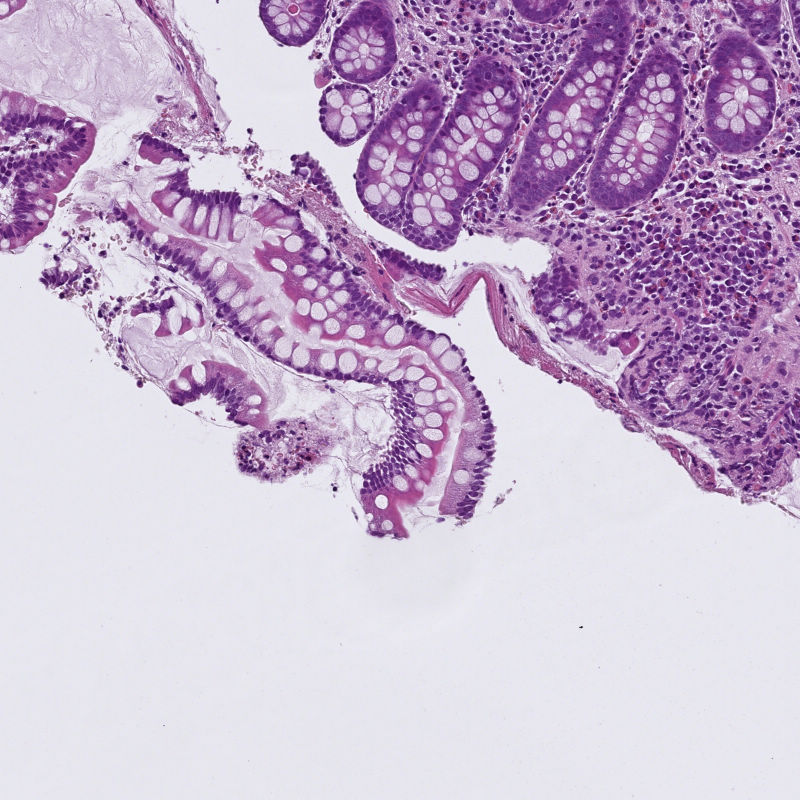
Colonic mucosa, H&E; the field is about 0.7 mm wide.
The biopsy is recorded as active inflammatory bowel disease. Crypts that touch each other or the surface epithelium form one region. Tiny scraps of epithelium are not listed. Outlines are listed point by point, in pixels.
Epithelium:
(0, 89) (0, 141) (24, 130) (55, 134) (55, 144) (48, 150) (0, 160) (0, 185) (13, 196) (8, 213) (0, 210) (0, 252) (26, 246) (46, 230) (55, 214) (57, 194) (68, 187) (92, 155) (98, 132) (83, 117) (22, 92)
(259, 16) (275, 40) (299, 47) (318, 34) (326, 17) (328, 0) (260, 0)
(364, 0) (332, 40) (329, 59) (345, 82) (323, 92) (319, 123) (341, 147) (371, 133) (355, 177) (364, 209) (416, 246) (445, 251) (461, 231) (466, 200) (508, 148) (523, 99) (511, 70) (483, 57) (448, 116) (442, 92) (425, 80) (373, 128) (377, 107) (365, 86) (393, 69) (398, 48) (388, 1)
(628, 0) (608, 0) (594, 14) (570, 69) (530, 129) (509, 182) (515, 209) (527, 214) (538, 208) (591, 152) (632, 41)
(511, 0) (522, 17) (537, 23) (556, 17) (571, 0)
(660, 46) (646, 57) (630, 82) (589, 173) (592, 200) (611, 212) (647, 198) (660, 187) (676, 154) (685, 90) (679, 61)
(732, 32) (712, 56) (704, 121) (714, 145) (739, 155) (757, 146) (771, 129) (777, 90) (761, 51) (744, 35)
(729, 0) (741, 20) (755, 32) (771, 34) (779, 27) (782, 0)
(142, 135) (138, 153) (157, 166) (165, 161) (177, 165) (156, 178) (164, 186) (151, 201) (186, 233) (214, 243) (239, 243) (237, 228) (244, 219) (274, 232) (274, 242) (263, 238) (256, 243) (256, 259) (281, 278) (280, 287) (292, 303) (293, 328) (306, 336) (316, 329) (326, 344) (307, 346) (304, 363) (296, 358) (302, 345) (296, 340) (289, 353) (281, 355) (279, 343) (287, 338) (283, 318) (262, 309) (265, 299) (255, 293) (247, 275) (219, 254) (208, 261) (209, 247) (178, 237) (132, 202) (114, 198) (108, 215) (126, 228) (130, 239) (198, 286) (232, 329) (272, 361) (303, 375) (389, 390) (394, 432) (378, 462) (363, 474) (359, 490) (368, 531) (376, 537) (403, 532) (403, 512) (433, 483) (458, 415) (461, 429) (439, 510) (466, 524) (486, 489) (496, 428) (462, 349) (446, 333) (408, 318) (396, 301) (375, 299) (307, 228) (294, 206) (256, 194) (194, 189) (187, 155) (169, 142)
(292, 154) (289, 157) (292, 174) (314, 187) (334, 208) (341, 208) (343, 203) (319, 160) (308, 151)
(376, 252) (378, 259) (397, 283) (400, 283) (405, 277) (412, 277) (431, 285) (439, 285) (444, 280) (446, 270) (438, 264) (413, 259) (404, 252) (392, 248) (382, 248)
(174, 299) (170, 298) (159, 303) (150, 304) (145, 309) (146, 313) (155, 314) (159, 318) (159, 324) (154, 331) (154, 334) (161, 339) (171, 336) (173, 333) (170, 323) (170, 311) (179, 308) (178, 303)
(170, 383) (169, 397) (176, 405) (209, 395) (224, 407) (229, 419) (241, 427) (259, 431) (268, 425) (266, 394) (246, 372) (229, 363) (204, 360) (201, 363) (204, 376) (199, 381) (193, 374) (194, 365) (190, 364)
(537, 279) (531, 291) (532, 310) (552, 335) (574, 339) (601, 357) (610, 350) (626, 356) (637, 348) (638, 332) (611, 332) (578, 296) (579, 285) (565, 267) (554, 265)
(635, 370) (627, 378) (626, 392) (631, 403) (658, 427) (672, 422) (676, 406) (664, 383) (647, 369)
Epithelium makes up about 40% of the tissue, in 15 regions, 6 cut by the border.